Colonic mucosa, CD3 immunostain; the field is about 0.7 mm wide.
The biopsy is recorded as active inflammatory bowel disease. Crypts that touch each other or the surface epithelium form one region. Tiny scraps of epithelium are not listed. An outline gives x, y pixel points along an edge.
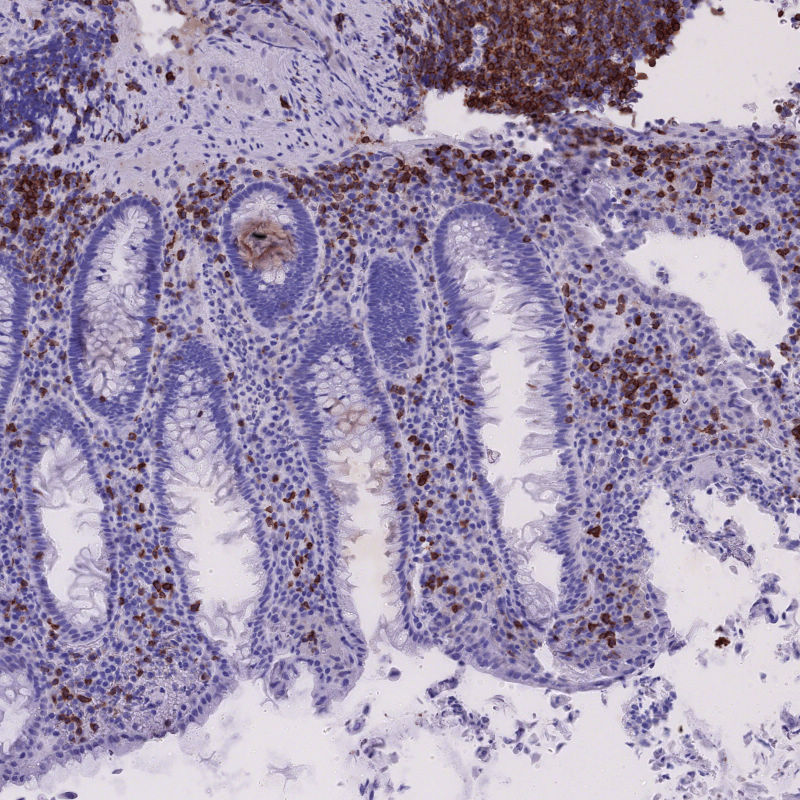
Epithelium makes up about 30% of the tissue, in 10 regions, 2 cut by the border.
Epithelium:
(0, 255) (0, 459) (7, 406) (20, 369) (31, 307) (28, 276) (19, 262)
(142, 196) (123, 200) (99, 223) (70, 301) (68, 363) (76, 391) (111, 421) (138, 409) (160, 304) (165, 231) (159, 208)
(258, 180) (229, 203) (222, 241) (251, 316) (272, 329) (306, 295) (317, 268) (318, 238) (294, 194)
(380, 255) (368, 274) (367, 331) (382, 370) (398, 378) (414, 367) (422, 346) (419, 288) (407, 263)
(472, 202) (441, 220) (433, 258) (472, 478) (516, 611) (543, 632) (589, 590) (577, 544) (583, 488) (567, 326) (529, 236) (501, 211); excluding (535, 549) (539, 548) (554, 554) (559, 559) (559, 575) (556, 592) (534, 578) (529, 564) (533, 558); excluding (497, 286) (506, 293) (496, 311) (500, 315) (510, 317) (512, 329) (521, 335) (519, 350) (524, 356) (524, 366) (527, 369) (536, 366) (536, 370) (530, 373) (525, 384) (525, 402) (516, 411) (517, 415) (527, 420) (531, 430) (523, 439) (521, 448) (529, 454) (531, 460) (556, 453) (555, 467) (552, 470) (530, 472) (520, 479) (523, 490) (533, 501) (553, 504) (554, 510) (544, 512) (538, 519) (520, 528) (509, 528) (503, 524) (508, 488) (501, 477) (493, 481) (488, 479) (488, 468) (498, 460) (498, 454) (483, 437) (484, 427) (498, 422) (497, 417) (490, 413) (489, 407) (495, 392) (487, 390) (485, 386) (493, 380) (487, 374) (491, 369) (491, 355) (502, 345) (503, 340) (479, 337) (477, 334) (490, 322) (489, 312) (495, 300)
(573, 182) (558, 226) (567, 249) (619, 281) (641, 304) (680, 314) (703, 349) (708, 385) (725, 419) (741, 424) (772, 446) (786, 446) (789, 430) (782, 422) (769, 377) (772, 353) (759, 349) (735, 329) (723, 341) (699, 303) (671, 288) (646, 283) (622, 262) (626, 253) (645, 241) (647, 233) (668, 232) (685, 238) (698, 237) (705, 229) (660, 210) (621, 203) (605, 187)
(712, 229) (710, 231) (711, 234) (718, 235) (729, 241) (739, 250) (744, 265) (748, 270) (759, 276) (761, 282) (768, 288) (768, 298) (770, 302) (778, 309) (778, 313) (782, 315) (783, 300) (777, 271) (763, 244) (755, 239)
(629, 678) (613, 673) (592, 680) (570, 680) (524, 672) (483, 647) (471, 644) (460, 648) (414, 624) (414, 590) (408, 568) (412, 508) (405, 453) (382, 378) (362, 335) (350, 318) (329, 311) (287, 378) (288, 403) (320, 504) (327, 584) (337, 621) (351, 641) (352, 670) (324, 672) (319, 660) (306, 656) (276, 659) (265, 619) (274, 582) (265, 513) (234, 437) (219, 359) (209, 344) (186, 339) (168, 355) (161, 370) (160, 400) (150, 439) (151, 490) (158, 534) (178, 581) (186, 620) (215, 665) (211, 686) (172, 724) (150, 732) (112, 731) (35, 763) (32, 755) (47, 716) (47, 698) (27, 658) (1, 653) (0, 794) (8, 786) (41, 787) (55, 769) (81, 765) (87, 758) (96, 763) (103, 757) (131, 752) (150, 740) (183, 737) (192, 726) (202, 727) (244, 682) (260, 681) (274, 701) (284, 702) (306, 670) (313, 677) (311, 702) (316, 715) (329, 714) (332, 704) (342, 701) (362, 679) (368, 653) (353, 598) (355, 585) (349, 575) (353, 559) (350, 547) (362, 531) (351, 514) (360, 497) (358, 485) (348, 479) (352, 468) (347, 453) (370, 454) (366, 487) (383, 500) (380, 517) (387, 528) (384, 540) (389, 560) (383, 577) (387, 587) (384, 595) (392, 614) (379, 619) (376, 632) (389, 646) (410, 656) (436, 649) (452, 659) (466, 659) (498, 679) (560, 691) (596, 691) (625, 684); excluding (184, 487) (210, 490) (216, 505) (227, 506) (237, 514) (242, 527) (224, 533) (221, 537) (225, 543) (241, 538) (252, 543) (253, 548) (243, 561) (255, 577) (254, 592) (232, 607) (224, 601) (207, 606) (199, 596) (202, 588) (195, 578) (200, 573) (190, 566) (196, 557) (182, 543) (191, 537) (184, 519) (194, 512) (195, 504) (182, 490)
(54, 401) (35, 416) (22, 452) (29, 569) (52, 626) (72, 643) (86, 643) (115, 610) (112, 495) (87, 431); excluding (68, 496) (85, 505) (85, 513) (93, 517) (87, 523) (95, 530) (99, 545) (96, 548) (88, 545) (78, 552) (70, 567) (73, 580) (67, 589) (67, 599) (61, 600) (52, 591) (48, 575) (59, 554) (43, 519) (45, 510) (65, 507)
(649, 583) (645, 587) (645, 592) (648, 596) (648, 604) (653, 614) (658, 618) (658, 631) (655, 645) (659, 650) (673, 650) (676, 648) (677, 644) (670, 637) (669, 614) (664, 608) (667, 596) (656, 585)